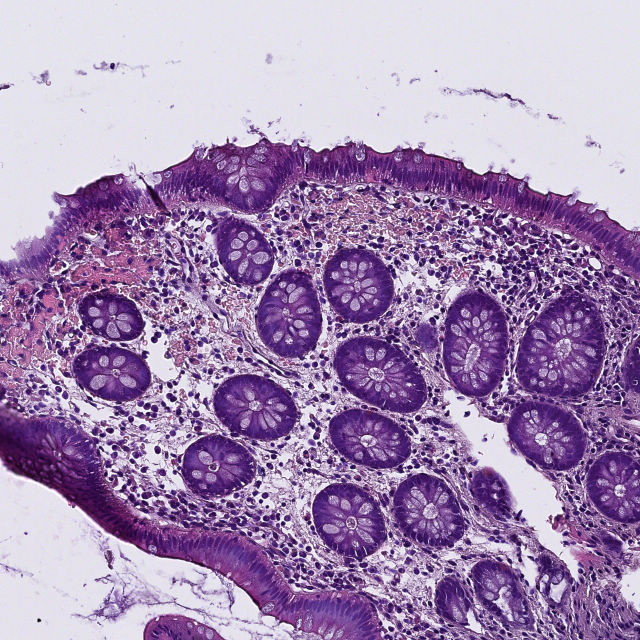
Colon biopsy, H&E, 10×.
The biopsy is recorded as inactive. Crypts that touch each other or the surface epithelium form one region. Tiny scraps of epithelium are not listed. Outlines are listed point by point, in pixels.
Epithelium:
0,259 0,281 42,275 56,257 96,221 145,213 176,203 210,204 253,214 269,208 287,187 301,179 343,186 380,182 393,188 471,203 491,203 572,236 637,279 639,230 626,229 605,211 572,195 540,192 506,173 478,173 455,159 420,149 378,152 363,144 351,143 315,150 299,144 273,143 264,137 247,147 231,143 197,147 184,161 164,168 159,173 160,181 154,186 148,185 144,191 131,185 122,173 102,176 72,193 55,191 51,199 59,210 56,214 52,210 48,213 53,223 45,234 19,240 12,249 15,256
230,218 219,227 216,234 219,260 236,283 243,286 259,285 269,277 273,269 275,251 257,228 244,220
347,248 325,266 325,291 332,307 346,321 367,323 387,310 395,286 388,268 376,254
103,290 87,296 79,306 79,314 93,333 113,343 83,352 74,361 73,371 90,394 124,403 140,398 148,390 152,374 141,356 113,343 136,339 145,324 132,301
215,393 213,407 220,421 235,434 253,440 277,440 294,428 298,418 290,393 266,377 241,374 226,380
289,269 268,286 257,308 255,324 271,351 286,359 297,359 316,347 324,320 308,275
337,350 338,379 357,398 400,414 416,412 425,402 427,386 421,372 396,346 360,336
422,325 417,329 415,333 415,338 421,347 428,350 433,350 437,346 436,331 429,325
470,291 448,311 442,361 456,391 481,398 503,379 510,334 500,304 484,292
589,298 577,293 557,298 528,327 516,361 526,389 570,400 595,385 607,342 602,317
639,337 629,350 623,366 623,377 627,387 639,395
0,406 0,457 39,480 55,481 108,533 144,553 225,576 263,615 319,639 385,639 364,600 348,593 294,590 244,538 163,526 135,514 107,483 101,458 82,429 57,417 22,418
217,434 199,439 184,455 182,477 185,484 204,499 242,489 256,473 256,462 246,448
333,484 316,497 313,504 314,526 334,553 347,559 362,560 384,544 384,515 378,502 365,489 352,483
331,422 329,434 335,448 359,466 387,470 402,464 411,452 411,441 405,430 395,421 372,411 350,409
412,475 394,496 393,512 398,526 420,545 451,548 467,526 457,498 440,478 425,473
484,468 476,474 471,491 487,514 501,520 510,514 513,498 502,477 492,469
520,404 508,422 511,443 545,470 565,472 575,467 587,446 577,420 547,403 526,401
605,454 595,462 588,474 588,496 610,520 625,525 639,522 639,462 623,452
144,632 144,639 226,639 211,626 178,614 158,617
435,592 437,613 459,627 469,625 469,611 473,613 475,620 484,626 476,614 473,592 479,603 503,623 522,629 533,621 518,575 508,565 495,560 484,560 473,568 469,576 472,581 471,587 460,579 447,577 438,585
540,555 535,561 537,589 551,607 558,610 563,609 569,603 572,594 573,578 563,563 551,556
Epithelium makes up about 45% of the tissue, in 22 regions, 5 cut by the border.